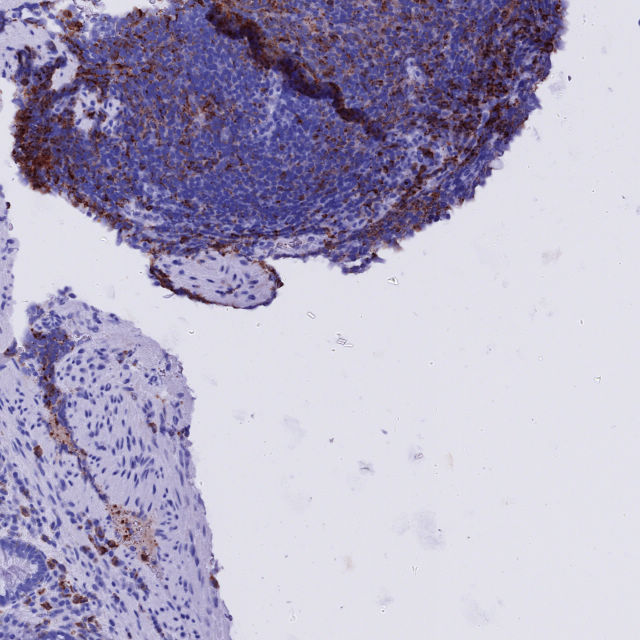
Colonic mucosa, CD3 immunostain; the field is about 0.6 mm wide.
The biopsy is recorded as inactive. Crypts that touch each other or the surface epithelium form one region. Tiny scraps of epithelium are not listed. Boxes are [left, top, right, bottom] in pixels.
Epithelium:
[0, 537, 47, 607]
Epithelium makes up under 5% of the tissue, in 1 region, 1 cut by the border.